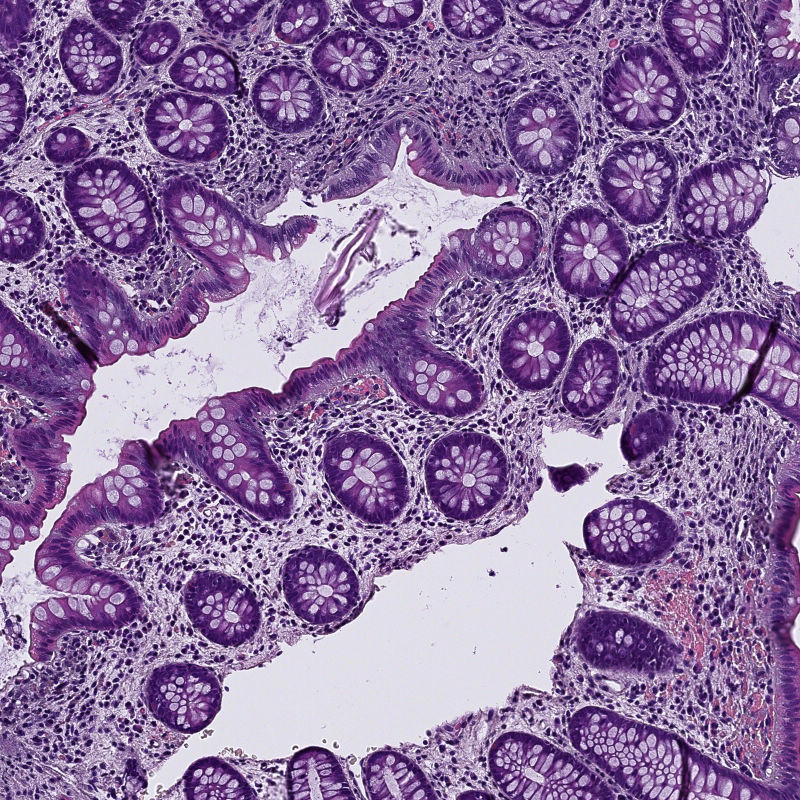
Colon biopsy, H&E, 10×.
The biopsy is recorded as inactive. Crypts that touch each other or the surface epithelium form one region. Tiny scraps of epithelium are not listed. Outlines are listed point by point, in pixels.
Epithelium makes up about 50% of the tissue, in 43 regions, 18 cut by the border.
Epithelium:
0,61 1,153 19,138 27,116 27,97 21,82
0,0 0,35 11,43 22,41 29,31 34,16 32,0
55,128 44,144 47,157 58,164 70,164 81,158 89,147 84,133 71,126
76,18 61,35 59,57 73,87 95,98 117,83 124,57 121,48 93,23
86,0 94,18 105,28 118,34 134,21 148,1
169,22 157,22 147,26 135,41 136,55 145,64 162,65 180,46 181,34 177,27
211,44 194,46 177,58 170,76 181,91 159,96 146,113 151,144 179,162 208,162 228,141 229,121 215,98 234,93 241,75 236,61
197,5 214,28 230,34 247,26 271,0 197,0
268,69 252,89 256,113 273,130 290,135 306,132 318,122 325,106 317,84 306,71 293,65
275,20 278,37 298,46 313,39 326,27 330,10 325,0 286,0
315,49 315,70 327,84 343,92 358,93 373,87 389,66 386,50 361,31 339,30
323,199 328,203 351,199 377,185 397,163 403,143 405,159 413,173 449,191 459,191 469,197 504,198 517,193 521,182 509,166 488,167 477,161 448,160 425,125 413,117 402,117 382,128 357,160 327,182
351,0 360,15 372,26 391,32 413,24 424,8 424,0
442,4 445,26 450,33 466,42 494,35 505,19 500,0 444,0
520,56 508,48 499,48 489,57 491,61 490,65 484,67 479,75 486,80 494,82 512,78 521,67 522,61
539,91 523,97 506,119 506,142 518,165 527,173 550,177 572,165 581,129 564,99
511,0 514,9 521,16 550,30 565,29 572,26 589,9 593,1
645,44 625,50 605,72 602,102 617,124 634,132 655,131 673,124 683,112 687,99 681,79 670,62
671,0 663,10 662,27 674,56 686,71 697,75 719,67 732,40 731,16 725,0
760,0 755,26 759,41 756,74 759,93 765,99 775,99 794,86 797,103 775,116 768,143 770,156 779,173 799,174 799,42 792,37 793,0
0,188 0,261 28,261 41,249 46,236 41,214 24,195
318,215 294,215 265,225 218,193 180,178 163,193 164,214 178,243 205,269 168,313 141,317 116,284 81,259 64,268 67,299 80,327 67,348 31,331 0,299 0,383 47,408 44,419 14,437 33,486 21,503 0,500 0,588 11,552 41,536 48,512 66,495 71,474 65,437 75,434 87,414 98,369 124,355 150,354 188,335 213,305 245,290 251,279 249,257 287,258 316,230
536,219 521,208 497,208 476,227 451,234 403,298 367,322 335,356 294,371 278,392 251,387 211,396 193,417 171,423 155,440 128,441 117,466 80,490 35,553 37,578 54,595 30,613 32,664 45,665 72,630 115,630 139,617 143,604 135,589 116,573 84,561 81,541 105,524 146,526 159,519 162,464 194,465 242,507 268,521 283,520 293,510 295,491 271,458 262,420 365,372 385,373 403,397 431,413 455,419 477,411 484,399 482,382 469,365 431,342 430,316 465,275 501,282 524,275 544,242
76,168 65,181 64,196 81,232 112,253 141,253 157,227 153,203 137,175 126,164 108,158
553,242 561,287 576,297 609,297 612,327 630,342 649,338 696,307 712,290 722,266 713,249 694,240 664,244 631,260 624,233 593,207 570,212
634,140 618,146 606,158 599,185 607,202 626,221 646,226 666,211 679,171 664,145
762,163 732,157 694,170 684,180 676,201 676,217 682,227 711,241 750,229 762,215 769,195
531,310 506,327 499,357 503,371 518,388 540,391 550,387 562,372 572,340 565,320 558,314
602,339 591,339 581,346 562,384 564,405 583,418 605,410 612,403 621,380 616,351
650,353 644,369 650,393 722,407 755,397 799,429 799,344 767,318 713,313 676,330
346,433 326,447 322,460 331,490 359,519 374,525 388,524 403,513 408,503 407,472 397,454 380,438 355,431
481,433 446,436 425,463 430,497 441,512 468,522 491,511 508,486 510,468 505,453 495,440
799,443 788,448 775,488 770,565 765,574 763,621 775,678 770,772 764,781 750,779 671,731 598,706 578,711 569,723 575,748 637,799 799,799 799,647 793,637 799,614 799,552 794,544 799,529
679,529 659,507 631,498 615,499 586,517 582,534 589,554 596,559 635,568 666,556 678,539
657,410 641,413 621,436 621,450 625,458 632,462 643,461 660,449 673,432 673,421
196,575 184,592 184,604 193,625 222,646 235,647 252,640 261,624 261,607 255,594 237,578 221,572
307,546 289,559 283,569 284,595 301,619 316,626 329,626 340,621 355,606 360,584 351,566 340,555 324,547
577,623 578,651 599,670 651,678 668,674 677,664 680,647 665,632 635,615 594,611
168,663 148,679 149,709 175,732 191,735 206,729 222,704 223,692 217,680 204,667 189,662
184,775 186,799 259,799 247,780 216,756 200,759
289,760 285,772 287,799 356,799 342,766 328,749 310,746
362,767 370,799 438,799 423,770 396,750 373,753
489,752 490,774 509,799 615,799 577,758 532,734 503,734